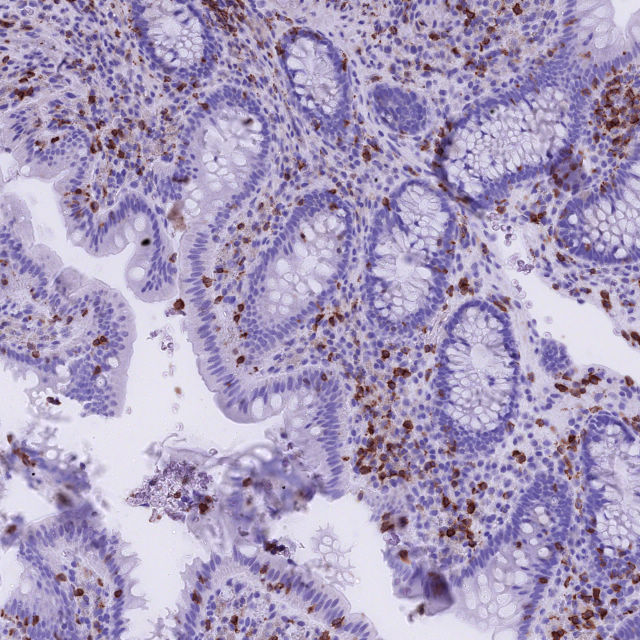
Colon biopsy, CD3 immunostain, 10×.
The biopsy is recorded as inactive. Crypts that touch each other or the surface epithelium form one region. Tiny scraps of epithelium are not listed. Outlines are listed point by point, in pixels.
Epithelium:
238,86 219,86 188,113 176,157 156,171 163,217 137,192 105,214 94,210 90,181 97,148 84,129 46,119 33,103 0,117 0,155 12,157 15,175 52,184 65,237 73,246 102,258 132,243 123,275 126,288 144,303 176,301 197,372 223,415 240,424 282,419 268,444 224,458 214,491 215,518 187,519 208,559 198,556 185,565 176,608 153,622 149,637 123,639 131,626 125,613 147,607 144,595 132,592 139,580 131,573 140,559 135,552 123,553 130,544 105,525 86,496 92,490 90,461 49,445 54,428 35,430 41,419 58,420 51,409 59,394 80,404 84,417 121,416 136,316 119,289 65,266 35,241 31,211 7,191 0,162 0,299 23,292 62,324 64,333 79,328 69,344 48,353 0,343 0,361 14,379 26,380 28,373 37,378 25,390 32,419 19,438 10,434 7,439 12,451 56,489 52,514 27,526 14,522 0,534 0,552 16,548 22,568 0,615 26,639 83,639 60,569 62,554 89,561 107,580 111,639 196,639 207,598 235,576 250,578 341,639 385,639 364,613 351,611 335,582 283,555 271,537 266,513 274,499 272,483 295,503 309,503 316,495 332,502 351,491 351,407 340,378 317,367 265,379 255,371 326,309 352,268 357,230 354,210 337,190 305,193 247,274 234,315 222,313 214,290 217,247 267,182 274,162 270,122 254,95
128,0 137,41 156,66 188,81 211,75 219,45 208,19 188,0
295,28 278,45 292,103 319,136 342,145 351,136 351,71 329,38
639,10 619,31 612,0 558,0 559,32 512,87 446,126 431,166 438,183 413,177 371,221 361,287 366,317 382,336 424,331 447,302 457,258 453,200 485,214 526,184 572,169 596,94 639,64
370,96 369,106 375,117 392,131 416,135 430,120 427,101 412,90 380,85
639,139 607,179 561,210 555,239 575,258 600,267 639,262
473,299 454,312 441,335 432,424 456,451 482,455 512,429 521,365 509,318
570,488 550,474 536,477 510,521 464,567 449,574 411,560 399,547 409,520 397,493 361,490 355,497 385,538 384,558 400,598 419,603 425,612 456,608 476,625 494,623 496,634 510,631 512,639 533,639 538,611 572,531
600,415 581,436 585,529 594,570 618,579 639,569 639,437
639,615 625,620 621,627 611,636 610,639 639,639
Epithelium makes up about 55% of the tissue, in 10 regions, 7 cut by the border.